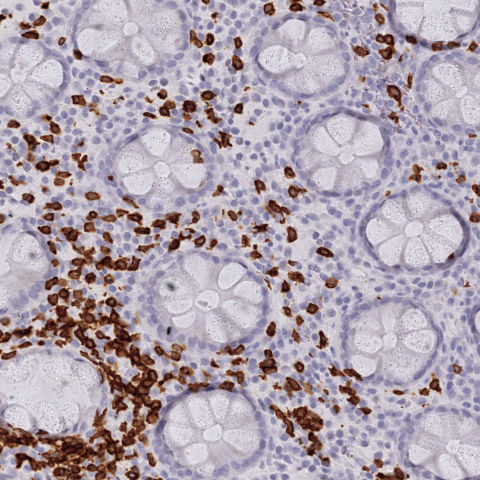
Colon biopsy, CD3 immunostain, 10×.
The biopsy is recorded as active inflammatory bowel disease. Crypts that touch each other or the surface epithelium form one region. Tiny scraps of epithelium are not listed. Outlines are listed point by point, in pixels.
Epithelium makes up about 45% of the tissue, in 14 regions, 8 cut by the border.
Epithelium:
11,33 0,39 0,119 35,121 59,109 72,84 71,66 49,41 34,33
69,21 75,55 122,83 139,85 172,73 193,46 192,23 176,0 83,0
146,118 101,154 96,177 115,203 154,217 180,218 214,191 217,148 179,119
255,33 249,49 254,71 286,99 318,102 353,79 350,47 338,27 321,14 289,11
339,105 301,125 291,140 289,160 306,189 321,199 344,202 380,189 393,176 396,151 390,123
383,0 390,31 430,53 412,83 425,122 458,137 479,136 479,56 463,48 479,31 479,0
23,220 0,224 0,319 37,303 58,282 62,266 51,240
142,283 139,314 148,330 189,354 242,352 265,333 273,313 265,279 232,252 190,247 163,259
430,183 388,192 360,221 361,247 384,273 436,275 454,267 470,251 471,224 455,202
0,356 0,424 37,439 82,435 108,405 110,389 101,369 70,347 24,345
243,385 221,380 198,382 167,398 152,432 151,447 158,463 172,476 226,479 244,474 261,462 269,446 270,426 255,397
422,302 380,295 344,315 337,337 339,362 349,377 383,390 406,390 425,379 441,357 445,332
479,301 472,306 466,314 467,327 469,329 469,342 474,348 475,354 479,360
405,417 394,443 400,464 413,477 479,479 479,413 453,404 429,403